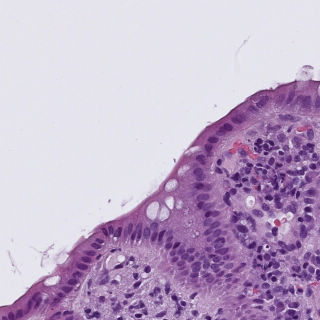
Colon biopsy, H&E, 10×.
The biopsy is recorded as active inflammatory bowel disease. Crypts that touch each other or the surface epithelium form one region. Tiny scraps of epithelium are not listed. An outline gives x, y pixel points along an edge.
Epithelium makes up about 45% of the tissue, in 1 region, 1 cut by the border.
Epithelium:
(319, 80) (259, 91) (209, 125) (152, 195) (81, 239) (52, 272) (0, 306) (0, 319) (85, 319) (75, 308) (76, 295) (92, 266) (114, 250) (148, 258) (179, 288) (211, 302) (218, 319) (275, 319) (250, 301) (249, 269) (213, 163) (230, 142) (268, 118) (319, 119)